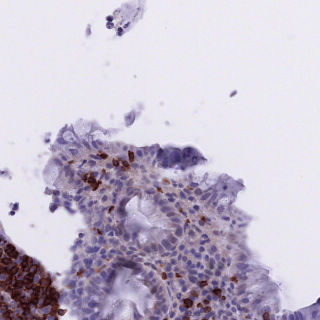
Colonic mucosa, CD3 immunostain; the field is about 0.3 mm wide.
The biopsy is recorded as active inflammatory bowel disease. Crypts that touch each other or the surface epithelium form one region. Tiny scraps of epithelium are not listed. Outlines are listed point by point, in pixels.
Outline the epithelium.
60,131 44,170 45,176 52,180 53,187 67,192 81,189 81,179 76,168 90,154 110,153 155,171 181,172 181,179 204,208 228,225 228,236 233,247 232,281 241,302 262,319 319,319 319,298 295,311 281,307 279,287 271,279 269,271 256,260 247,243 246,230 252,219 236,206 238,194 245,190 242,179 224,173 215,178 207,173 198,176 195,169 205,165 207,160 190,146 163,147 158,143 137,146 122,141 103,140 96,136 100,128 95,122 87,123 82,134 74,126 66,126
128,186 116,209 118,234 148,255 170,252 183,234 180,216 155,190 142,185
83,289 78,319 125,319 119,315 126,303 122,295 129,292 138,296 142,311 133,302 128,319 162,319 169,307 164,284 154,273 130,259 115,261
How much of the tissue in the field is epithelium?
About 40%.